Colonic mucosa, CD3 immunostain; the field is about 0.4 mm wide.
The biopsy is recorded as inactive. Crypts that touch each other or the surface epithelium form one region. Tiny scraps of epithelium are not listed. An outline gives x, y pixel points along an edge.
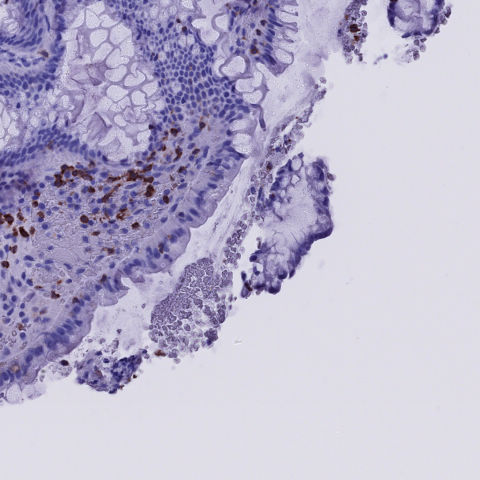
Epithelium makes up about 50% of the tissue, in 3 regions, 2 cut by the border.
Epithelium:
302,0 266,0 248,45 238,30 252,0 48,0 49,14 34,0 0,0 0,45 36,51 51,39 42,67 0,68 0,169 72,161 125,168 148,157 176,123 200,129 210,152 158,234 78,291 23,354 0,363 0,398 80,348 100,310 170,272 244,164 262,154 270,82 296,61
389,0 389,24 393,30 407,38 433,34 442,20 444,0
302,154 280,168 270,195 257,205 264,234 251,257 251,279 263,291 276,291 333,227 325,170